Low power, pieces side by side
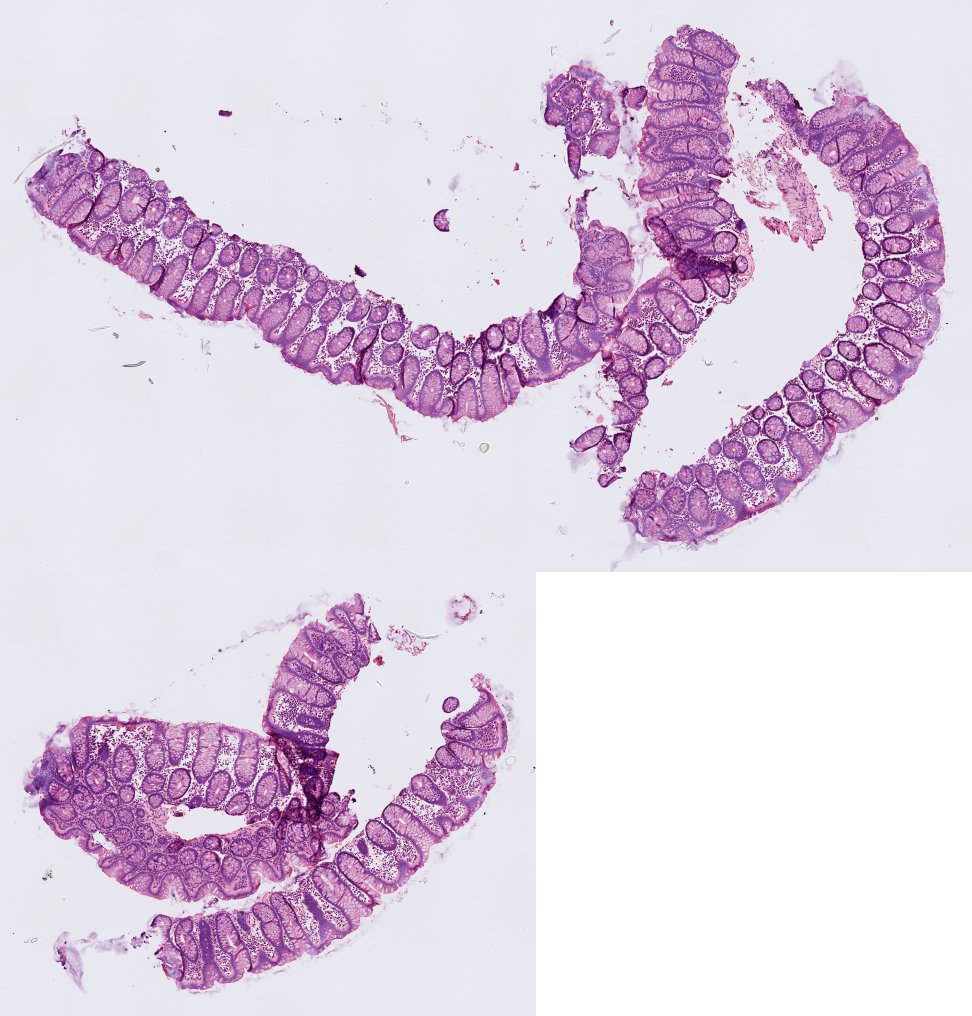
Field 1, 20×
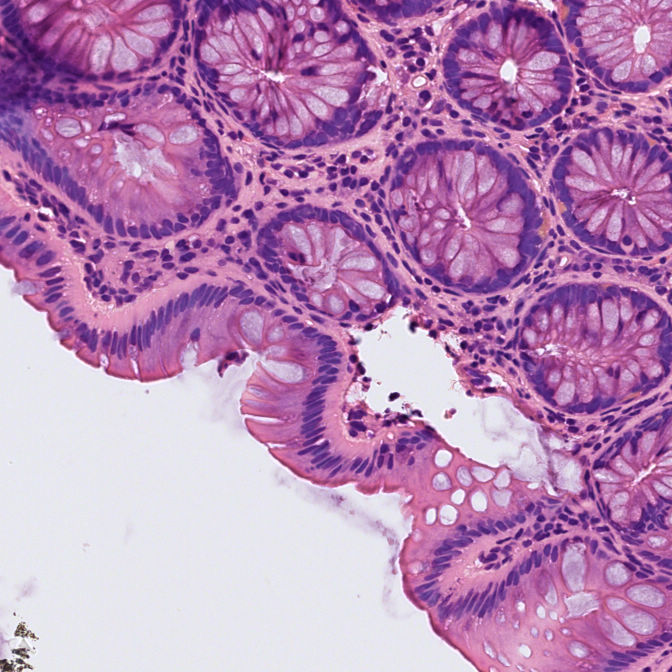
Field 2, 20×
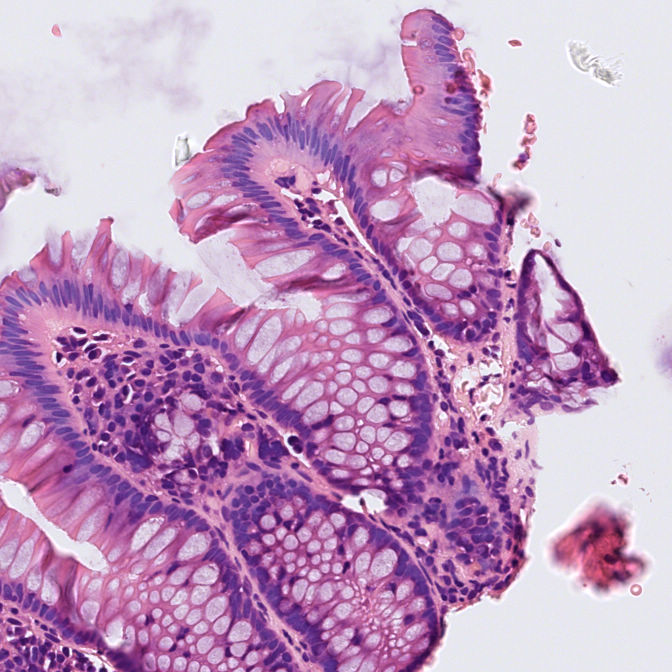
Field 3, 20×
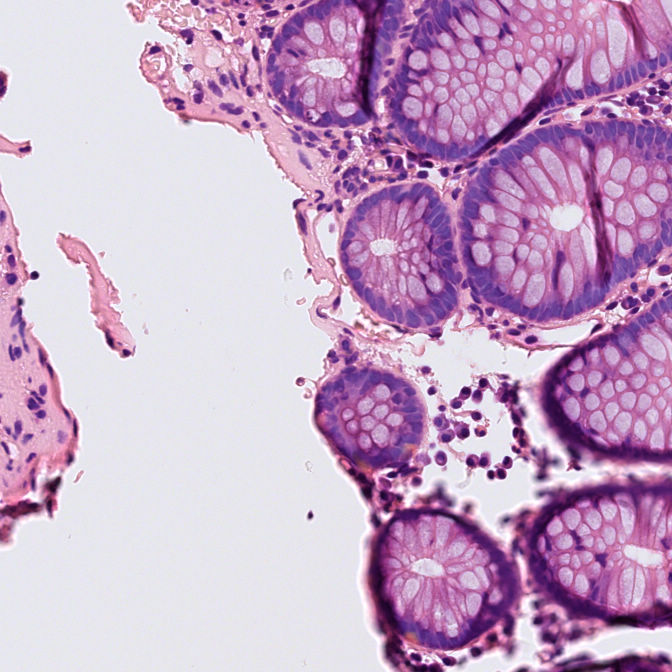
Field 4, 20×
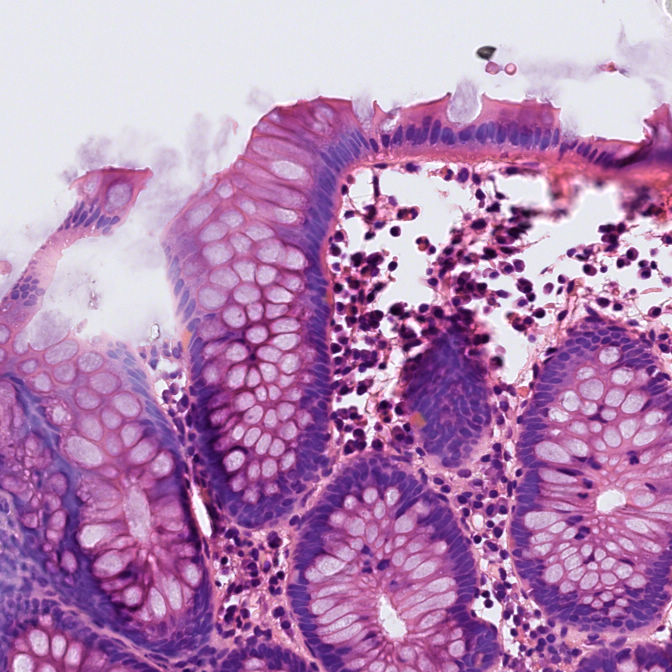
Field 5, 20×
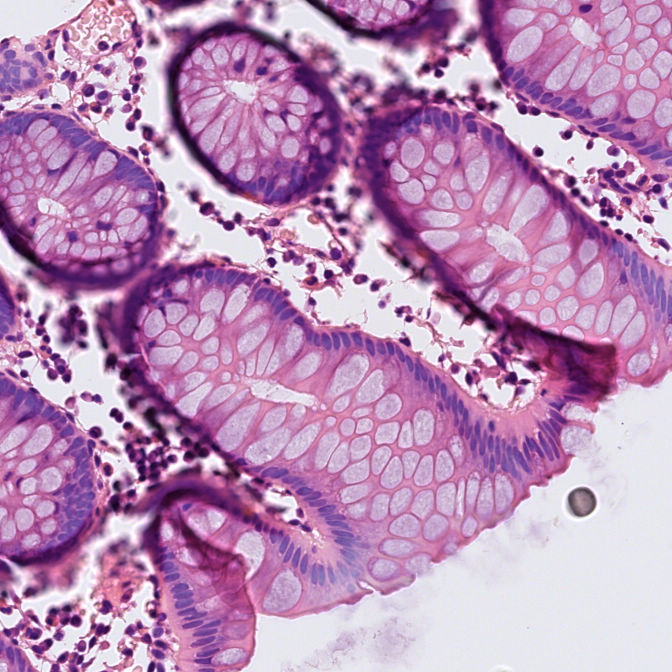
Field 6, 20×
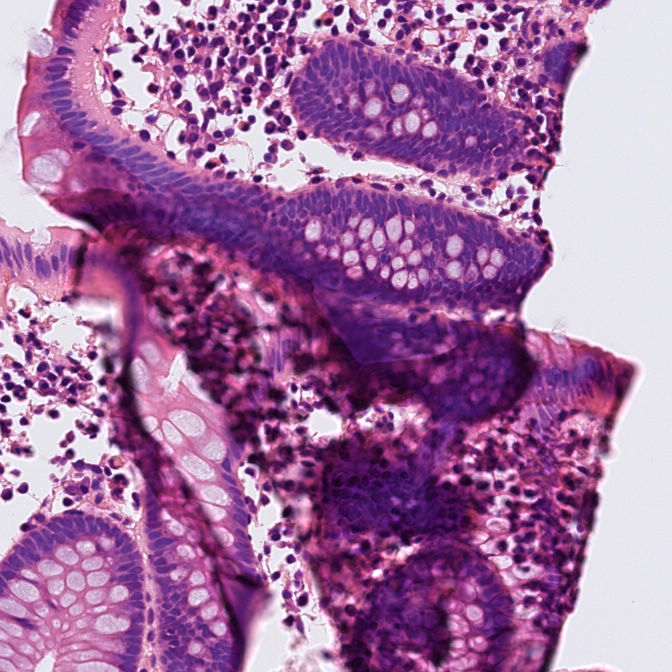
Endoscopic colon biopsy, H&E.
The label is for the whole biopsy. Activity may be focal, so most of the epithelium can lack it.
Inactive: the epithelium is free of neutrophils.